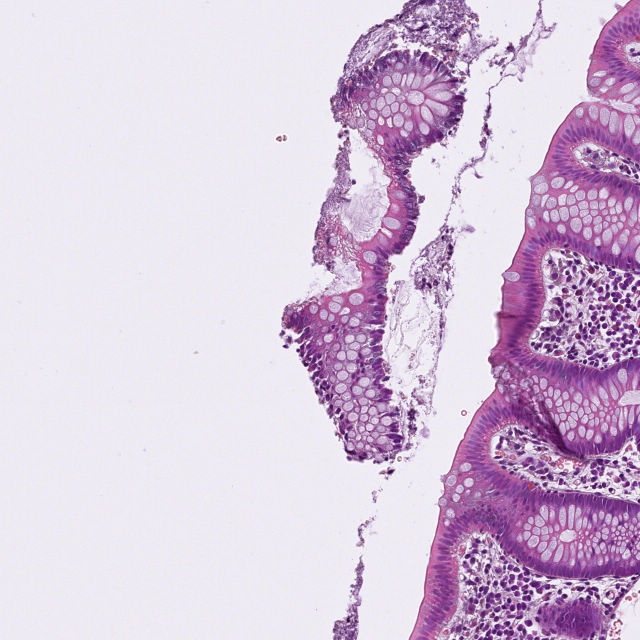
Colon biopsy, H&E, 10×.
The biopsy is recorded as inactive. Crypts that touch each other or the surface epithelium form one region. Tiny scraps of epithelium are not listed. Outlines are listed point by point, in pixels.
Epithelium makes up about 55% of the tissue, in 3 regions, 2 cut by the border.
Epithelium:
426,52 397,50 367,62 333,98 336,113 364,115 368,145 389,179 388,205 376,233 355,252 359,285 289,307 284,314 347,453 361,462 394,457 403,445 401,415 390,404 393,392 385,385 390,370 381,343 389,258 404,250 417,227 413,160 459,122 466,99 453,71
639,0 601,31 586,80 596,99 569,113 530,179 523,237 503,275 499,338 489,358 494,389 443,480 410,639 441,639 459,602 460,553 473,534 490,535 510,556 553,578 639,574 639,503 543,490 493,459 493,440 508,426 524,426 576,460 615,453 631,441 639,452 639,358 594,368 532,348 547,298 544,262 552,251 639,272 639,185 587,167 578,156 584,147 598,146 639,163 639,69 629,59 629,47 639,44
603,618 600,610 593,604 578,599 559,600 543,606 537,614 536,621 552,634 583,639 594,634 600,628